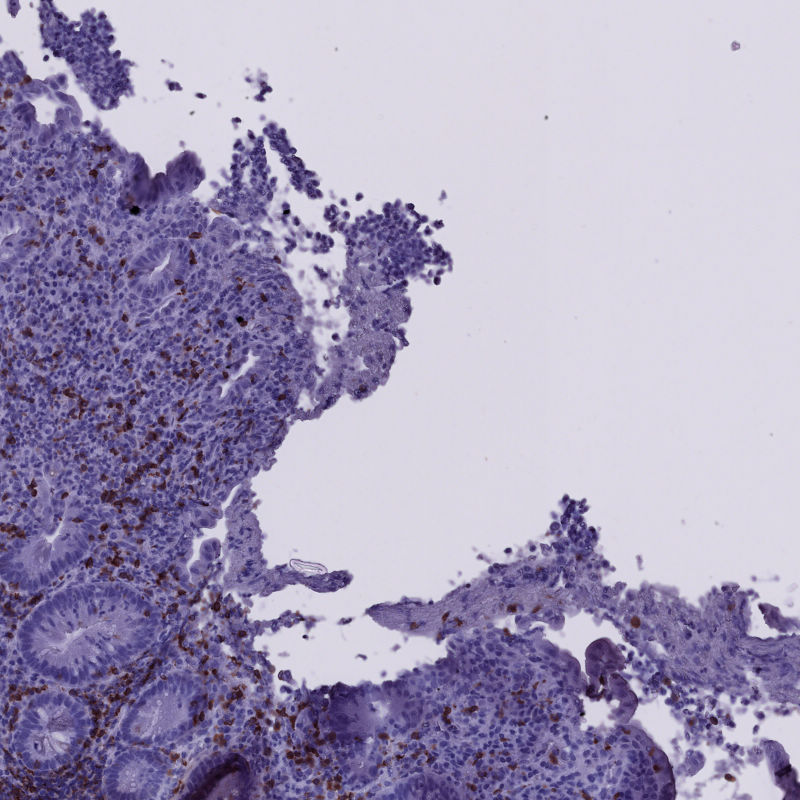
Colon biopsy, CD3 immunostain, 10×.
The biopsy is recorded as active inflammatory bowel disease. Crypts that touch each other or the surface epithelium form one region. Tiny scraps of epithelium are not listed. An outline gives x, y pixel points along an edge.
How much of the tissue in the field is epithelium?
About 20%.
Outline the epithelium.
15,96 14,112 25,130 42,144 69,129 91,130 121,175 122,193 134,204 168,202 194,191 207,178 202,159 190,149 169,160 163,171 153,173 140,154 119,142 99,119 83,119 75,99 54,77 29,79; excluding 35,100 45,98 56,105 54,112 54,120 50,124 41,123 38,120 37,111 33,104
20,207 0,211 0,291 9,271 32,254 42,232 35,216
187,242 160,238 140,252 128,271 132,292 143,301 171,297 195,271 196,255
53,463 35,470 33,520 0,554 0,577 19,590 36,590 59,579 93,548 102,530 94,502 71,492
158,608 126,585 69,587 22,626 20,651 33,671 58,683 98,682 148,649 160,630
521,615 515,624 518,633 562,663 576,691 606,704 610,709 607,718 616,729 629,734 647,754 656,777 659,799 677,799 679,781 697,775 705,767 707,758 700,749 691,747 680,750 677,760 672,760 636,718 643,698 627,682 627,663 622,646 607,637 595,640 585,651 585,667 582,668 570,651 545,638 545,624 554,631 563,628 565,616 561,611 544,610
61,693 38,696 24,713 15,736 15,750 30,769 63,766 74,759 87,736 86,712
207,683 186,673 174,673 149,688 131,706 120,727 128,750 110,766 103,786 109,799 150,799 157,795 171,771 166,758 150,747 180,740 204,723 212,706
256,782 240,755 216,753 196,766 175,799 255,799
450,662 438,658 411,673 379,683 369,679 356,684 340,680 334,683 329,695 332,727 345,737 366,742 414,729 428,702 446,683
769,742 763,748 763,751 768,760 774,780 783,793 781,799 799,799 797,773 783,750 775,743
462,787 448,777 426,773 402,782 376,799 465,799